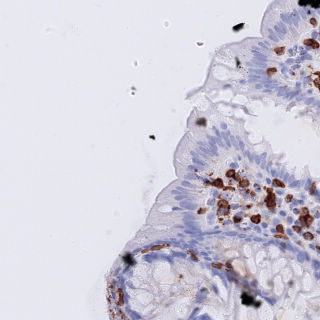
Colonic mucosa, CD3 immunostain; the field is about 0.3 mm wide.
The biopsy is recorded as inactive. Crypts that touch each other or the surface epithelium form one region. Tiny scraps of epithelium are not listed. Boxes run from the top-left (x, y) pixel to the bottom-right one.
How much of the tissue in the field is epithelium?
About 75%.
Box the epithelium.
(107, 0) to (319, 319)